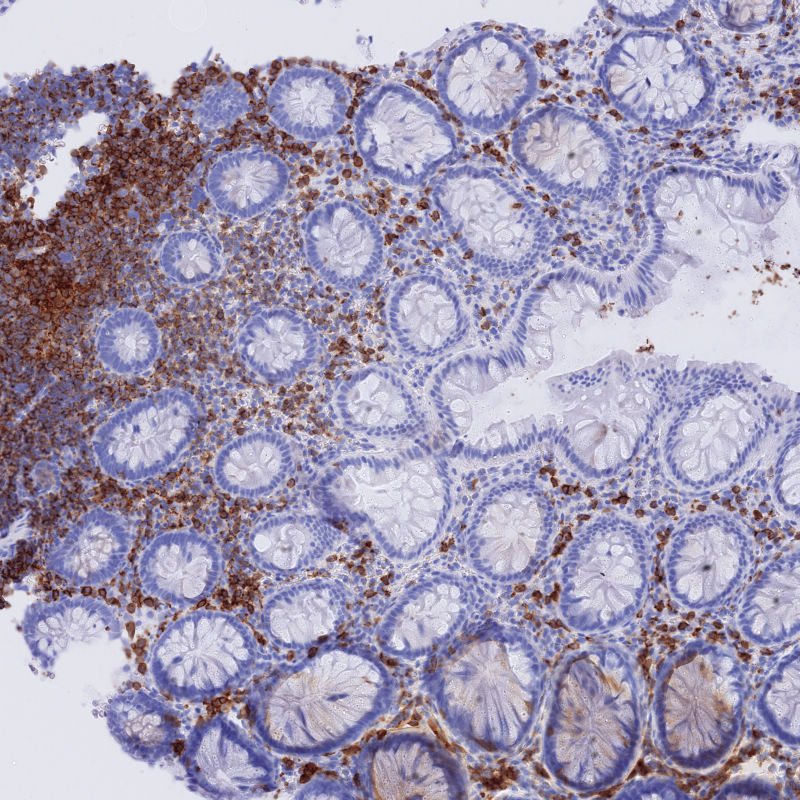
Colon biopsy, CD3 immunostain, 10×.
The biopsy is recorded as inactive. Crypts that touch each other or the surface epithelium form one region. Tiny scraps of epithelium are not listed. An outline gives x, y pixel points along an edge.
Epithelium:
236,78 222,76 204,92 197,108 202,119 212,124 223,124 238,119 249,105 249,97
304,63 276,79 266,103 280,127 295,136 321,141 343,125 349,94 337,72
385,85 356,119 356,145 379,176 401,186 418,186 452,161 456,136 430,102 404,86
482,31 444,59 437,90 460,124 493,134 515,121 534,99 540,73 515,40 499,31
516,127 512,152 541,188 601,207 617,200 623,174 622,143 603,124 570,108 550,105
597,0 609,18 641,28 614,43 599,68 616,109 638,124 683,131 703,121 715,97 711,68 683,36 663,30 680,17 687,0
709,0 720,22 736,32 764,28 773,22 783,0
187,231 176,234 165,244 160,263 169,276 182,284 194,285 206,281 219,270 220,258 217,246 206,235
275,153 256,148 221,159 205,180 217,206 233,216 249,218 279,202 290,177 286,164
799,145 789,145 788,156 765,166 758,178 686,165 655,172 642,188 652,240 632,269 604,276 562,266 545,275 523,300 502,343 464,353 434,375 427,393 433,416 408,384 389,370 370,367 349,374 337,387 336,404 344,424 371,439 394,443 396,451 340,459 313,489 312,513 278,516 250,531 245,544 254,561 272,573 294,574 315,565 354,529 361,529 389,557 411,562 442,535 461,465 496,463 544,450 560,454 586,477 600,479 632,463 663,421 667,422 665,462 677,481 693,489 728,481 777,437 774,495 786,513 799,519 799,391 759,372 751,363 710,364 693,359 679,370 675,355 615,350 592,365 546,381 551,400 561,410 561,421 553,413 508,424 500,420 473,444 467,433 471,410 451,407 454,400 465,404 510,377 535,375 552,365 552,331 559,324 542,309 550,301 576,300 578,308 569,322 573,328 588,310 600,318 611,312 638,318 664,302 679,270 701,264 698,256 668,238 675,235 668,223 681,225 684,211 676,208 679,198 695,195 700,203 715,202 718,183 725,200 716,212 761,226 762,238 770,239 769,225 792,194 799,206; excluding 363,466 372,474 371,482 374,484 381,484 388,473 399,475 403,472 407,473 406,480 402,479 400,486 400,500 403,504 409,505 405,520 394,518 388,522 379,523 368,511 355,504 357,498 354,492 355,482 360,480 357,472
339,200 312,216 305,234 307,260 322,279 337,289 365,288 382,270 385,239 372,216
436,177 433,201 469,262 498,280 517,279 536,267 549,247 550,227 534,204 486,168 464,165
127,306 100,329 98,351 113,369 137,373 156,360 161,350 161,337 150,317 138,308
286,309 261,313 239,338 251,368 272,386 303,376 319,354 313,328
415,274 395,286 389,306 390,327 403,354 438,357 465,342 471,321 450,283 433,274
114,514 95,509 83,515 63,535 46,567 80,585 112,579 126,566 128,534
199,408 189,397 175,390 138,402 117,414 98,433 95,451 99,463 123,480 158,476 201,436 203,418
295,444 269,431 234,439 217,457 216,479 234,501 270,495 294,472 298,461
531,480 512,480 487,491 467,529 469,562 475,571 496,583 530,579 542,565 556,531 554,501; excluding 521,513 517,520 523,527 523,529 517,533 517,536 513,541 506,542 501,534 493,535 490,533 491,527 496,527 501,530 505,529 509,525 508,519 516,511 519,511
722,511 689,520 669,549 666,570 670,591 692,609 720,604 739,583 748,563 751,542 740,525
113,611 101,602 84,598 36,603 25,614 23,637 33,656 44,667 50,667 67,649 73,626 86,637 92,630 100,630 111,641 119,640 122,626
168,533 151,545 139,563 146,590 173,607 187,607 211,597 224,574 214,544 192,532
238,618 218,610 201,610 167,627 151,648 151,670 159,688 169,696 194,701 224,696 239,688 254,672 257,653 249,630
337,583 288,587 261,612 260,624 273,641 306,654 298,664 281,665 249,684 239,698 252,727 277,752 324,755 352,742 394,703 394,683 383,659 363,644 338,640 350,599
415,584 385,617 381,648 402,660 426,660 420,678 452,733 478,750 509,753 541,707 546,677 539,652 496,622 460,631 471,594 456,575
616,513 581,529 563,560 559,609 581,632 608,631 631,619 649,583 647,538 638,524
799,546 776,556 744,595 739,623 756,644 780,643 799,633
104,707 107,725 126,752 151,762 169,758 175,751 179,730 173,713 142,690 123,692
194,728 180,757 193,785 214,799 260,799 276,790 271,763 236,725 210,717
352,761 363,799 469,799 461,763 424,732 378,737 362,744
617,646 594,646 568,660 549,703 544,760 559,782 587,794 622,776 641,737 636,670
696,640 657,665 653,709 665,754 681,767 702,770 716,764 739,737 748,690 736,655
799,649 778,665 764,683 757,701 758,711 771,733 785,744 799,746
293,799 357,799 344,781 334,777 316,778 306,783
692,799 682,785 670,779 657,779 647,785 640,785 614,799
714,799 784,799 774,785 760,779 731,783
Epithelium makes up about 50% of the tissue, in 36 regions, 10 cut by the border.